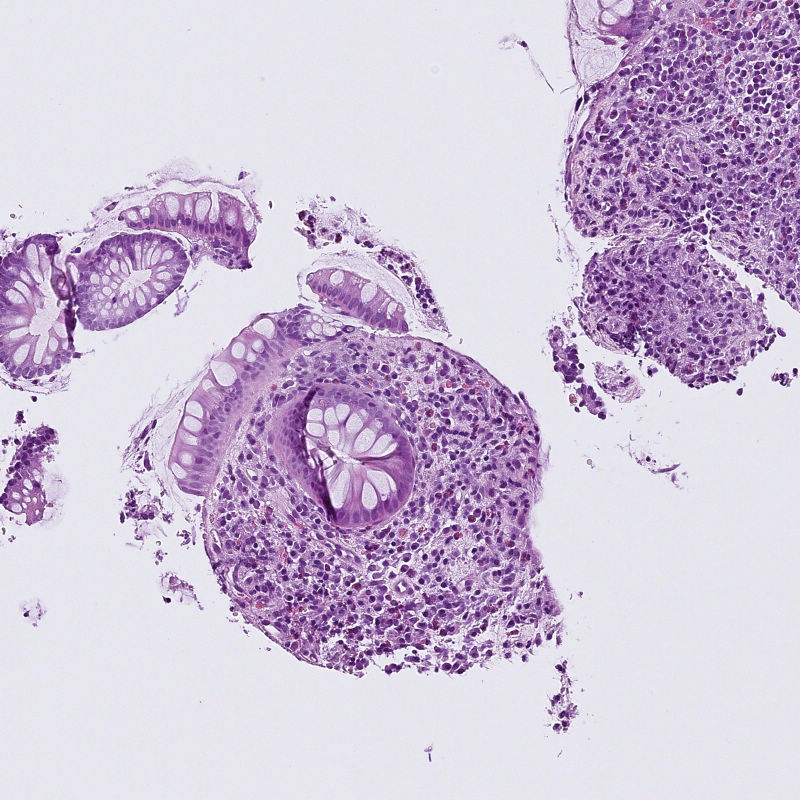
Colon biopsy, H&E, 10×.
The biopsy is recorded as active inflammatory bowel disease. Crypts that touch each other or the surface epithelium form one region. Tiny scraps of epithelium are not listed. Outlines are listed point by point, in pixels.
Epithelium makes up about 20% of the tissue, in 6 regions, 3 cut by the border.
Epithelium:
597,0 598,28 605,35 623,40 622,50 637,45 653,23 654,0
243,204 222,193 214,199 168,192 120,215 138,234 116,235 64,259 54,236 28,238 0,265 0,363 17,379 44,377 75,355 78,322 89,331 106,331 142,318 180,287 190,265 183,247 164,233 226,238 248,248 254,232; excluding 48,279 57,299 57,305 61,308 61,313 56,322 64,327 65,334 62,335 52,327 48,331 48,339 43,353 39,359 36,359 37,344 40,340 37,335 30,331 30,326 37,314 38,304 44,299 41,290 42,281; excluding 150,270 151,271 150,277 141,285 135,287 133,289 132,295 130,295 127,292 124,293 121,292 121,285 124,282 125,278 130,275 132,270 135,271
355,328 300,304 259,317 235,337 218,360 233,371 233,381 221,384 210,368 188,399 200,406 202,414 186,410 174,434 168,467 178,488 186,494 207,497 220,472 232,431 260,392 297,351 327,345 354,333
306,275 305,284 327,307 334,309 339,315 354,318 378,330 393,333 409,330 404,307 382,288 378,287 368,299 364,298 364,290 369,282 367,279 338,267 325,267
46,425 27,436 16,449 8,469 11,477 0,496 0,504 16,515 24,514 31,525 44,517 45,473 42,463 54,460 51,446 59,443 56,430
314,387 272,422 270,443 333,522 357,528 385,521 405,504 415,479 406,436 366,394